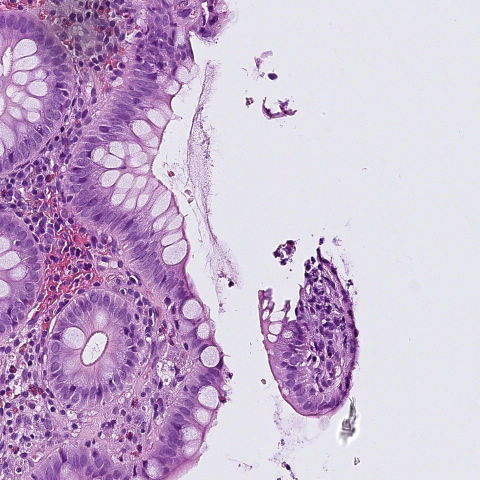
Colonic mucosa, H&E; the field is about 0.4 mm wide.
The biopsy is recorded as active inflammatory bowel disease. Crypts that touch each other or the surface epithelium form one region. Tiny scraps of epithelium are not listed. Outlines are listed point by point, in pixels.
Epithelium:
0,9 0,63 7,49 8,73 0,75 1,175 31,157 72,104 75,76 65,48 43,22
224,0 140,0 142,29 132,45 127,71 78,148 67,177 75,211 117,241 137,276 167,307 196,367 151,449 137,463 118,463 88,446 65,447 24,479 175,479 199,459 225,398 224,353 186,271 190,255 177,262 164,257 164,241 171,231 167,223 157,224 171,213 179,215 180,209 172,198 163,212 153,213 157,195 168,190 153,173 155,156 149,141 135,126 143,123 153,137 162,137 162,128 149,113 170,109 182,89 180,73 195,64 191,34 212,43 229,22
0,213 1,340 27,320 42,286 42,259 20,221
105,290 87,292 54,328 47,355 54,391 65,404 81,411 121,392 132,381 145,347 132,310; excluding 104,334 106,337 106,343 102,353 95,361 86,364 83,361 83,352 87,344 95,334
261,289 257,293 260,329 270,369 282,397 295,411 306,417 317,418 334,414 344,404 348,390 342,386 329,393 320,392 314,385 314,379 308,375 308,325 305,316 297,314 290,319 290,309 285,307 283,317 272,320 271,314 275,306 272,290
Epithelium makes up about 50% of the tissue, in 5 regions, 3 cut by the border.